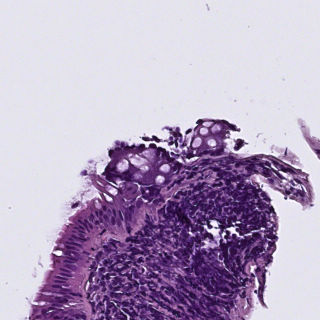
Colonic mucosa, H&E; the field is about 0.3 mm wide.
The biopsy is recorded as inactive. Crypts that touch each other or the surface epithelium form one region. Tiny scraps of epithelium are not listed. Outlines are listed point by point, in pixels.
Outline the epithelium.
224,120 201,120 190,132 188,152 194,157 205,160 220,156 226,148 229,136 229,124
169,152 154,143 122,143 111,151 98,196 62,230 30,319 87,319 84,281 93,246 129,231 149,208 149,194 169,187 180,169
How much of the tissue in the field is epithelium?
About 25%.